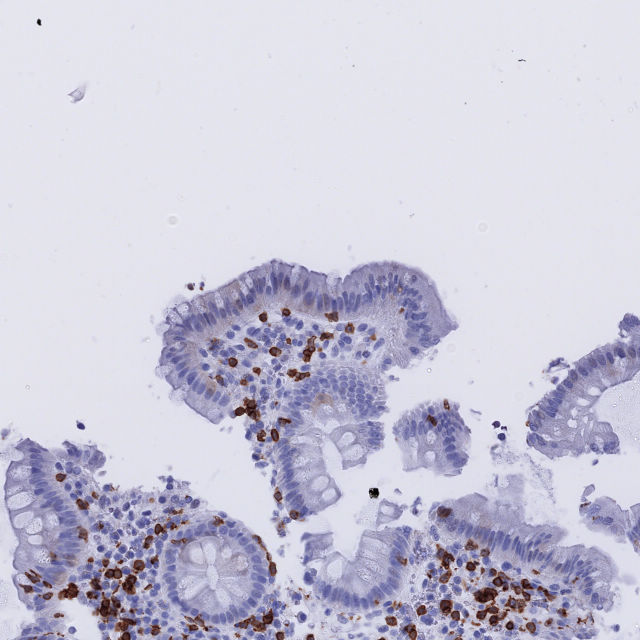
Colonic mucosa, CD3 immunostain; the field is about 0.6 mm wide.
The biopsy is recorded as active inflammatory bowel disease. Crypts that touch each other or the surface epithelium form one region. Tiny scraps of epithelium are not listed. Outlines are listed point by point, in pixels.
Epithelium:
414,267 371,263 333,277 270,262 180,301 165,316 159,368 182,401 210,423 235,413 233,397 198,355 211,335 274,308 329,321 377,316 396,326 397,337 378,362 322,367 288,394 273,435 280,489 299,521 341,498 328,471 325,443 335,447 347,469 379,451 386,435 380,419 389,409 386,387 395,380 389,371 407,366 452,329 437,288
638,318 629,316 620,325 616,343 579,361 525,420 525,442 550,456 616,452 619,438 611,424 599,417 597,406 610,388 639,372
27,437 12,447 2,486 17,542 11,580 20,603 33,614 32,622 13,639 70,639 62,634 68,619 57,592 85,556 90,535 59,486 55,466 60,460 97,472 107,457 96,446 72,441 55,455
404,503 385,500 376,506 373,526 352,557 335,549 330,533 308,532 304,582 326,602 351,611 377,607 394,596 408,573 410,526 397,523 407,508
406,412 393,426 393,435 411,464 451,474 465,467 471,431 457,404 423,403
435,507 434,520 454,538 557,577 595,609 613,605 617,568 612,558 597,547 566,544 567,532 555,524 529,522 520,498 507,501 471,495
580,505 580,512 589,528 629,542 633,549 639,550 639,505 623,509 606,498
208,517 168,545 163,580 173,603 197,622 231,626 250,615 265,593 266,548 240,521
Epithelium makes up about 50% of the tissue, in 8 regions, 3 cut by the border.